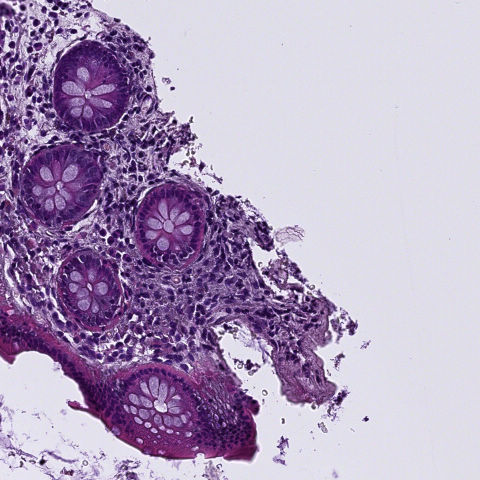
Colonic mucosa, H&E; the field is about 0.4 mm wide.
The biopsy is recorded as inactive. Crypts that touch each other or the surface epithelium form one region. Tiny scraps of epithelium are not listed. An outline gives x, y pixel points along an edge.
Epithelium:
85,41 59,62 54,107 69,127 95,133 120,119 129,105 132,88 119,60 99,44
72,145 37,155 22,172 21,196 34,217 50,229 78,221 100,192 103,176 89,153
83,249 70,256 59,269 58,297 76,322 95,330 115,321 123,291 108,261 89,249
165,184 154,188 140,205 134,238 155,266 175,269 195,259 203,243 205,223 192,191
0,267 3,360 24,352 47,356 78,386 91,414 116,437 150,456 239,461 254,455 254,405 226,369 212,362 187,374 156,364 117,371 96,368 9,296
Epithelium makes up about 35% of the tissue, in 5 regions, 1 cut by the border.